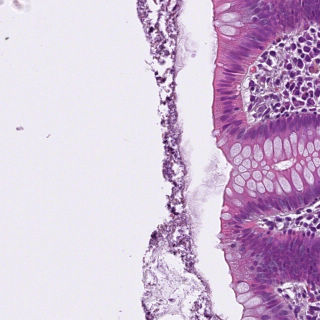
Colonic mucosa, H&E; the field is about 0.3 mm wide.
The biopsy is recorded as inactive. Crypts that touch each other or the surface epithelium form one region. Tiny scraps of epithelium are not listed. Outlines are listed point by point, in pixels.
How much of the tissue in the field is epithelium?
About 50%.
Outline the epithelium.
211,0 217,42 213,134 232,167 222,196 220,246 241,319 295,319 279,288 319,287 319,237 272,234 262,220 319,199 319,114 249,121 242,83 278,36 319,26 319,0